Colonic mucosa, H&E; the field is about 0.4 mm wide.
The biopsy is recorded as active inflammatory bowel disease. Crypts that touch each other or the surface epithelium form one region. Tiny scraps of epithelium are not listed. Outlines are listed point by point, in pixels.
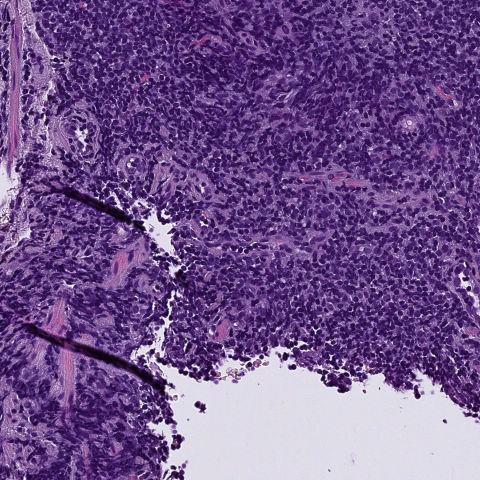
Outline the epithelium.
There is no epithelium in this field.